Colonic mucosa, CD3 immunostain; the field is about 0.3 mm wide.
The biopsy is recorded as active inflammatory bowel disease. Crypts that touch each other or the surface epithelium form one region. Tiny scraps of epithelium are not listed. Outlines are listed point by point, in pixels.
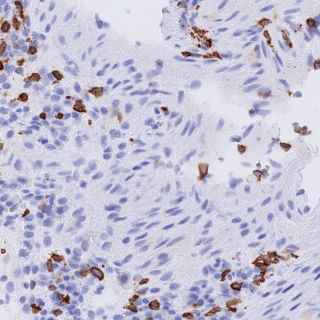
There is no epithelium in this field.